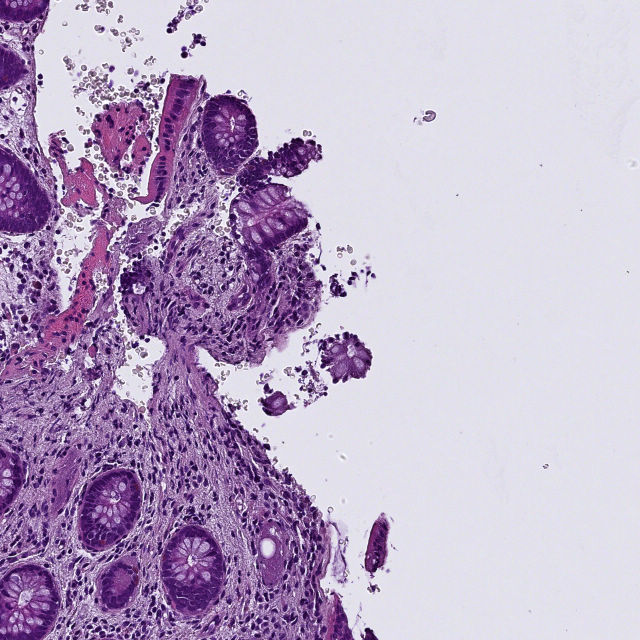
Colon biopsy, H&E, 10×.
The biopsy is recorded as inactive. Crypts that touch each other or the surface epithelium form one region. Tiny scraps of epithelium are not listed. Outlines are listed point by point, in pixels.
Epithelium makes up about 20% of the tissue, in 13 regions, 6 cut by the border.
Epithelium:
(0, 45) (1, 91) (15, 85) (25, 74) (26, 68) (22, 60) (15, 53)
(0, 19) (18, 23) (31, 21) (46, 11) (51, 0) (0, 0)
(193, 75) (176, 75) (166, 91) (158, 126) (156, 155) (151, 165) (147, 194) (144, 201) (153, 207) (160, 204) (172, 184) (180, 139) (201, 85)
(218, 96) (205, 108) (202, 141) (216, 168) (226, 173) (240, 170) (240, 189) (230, 206) (229, 220) (251, 278) (264, 293) (273, 286) (271, 251) (300, 233) (309, 222) (307, 210) (290, 194) (290, 188) (272, 182) (271, 177) (297, 176) (311, 160) (321, 158) (321, 148) (312, 140) (295, 138) (266, 158) (257, 157) (244, 165) (259, 143) (255, 117) (243, 101)
(0, 148) (0, 233) (37, 231) (50, 216) (49, 196) (23, 162)
(350, 333) (331, 338) (322, 345) (322, 363) (338, 382) (359, 379) (366, 375) (371, 366) (371, 351) (357, 336)
(0, 448) (0, 518) (18, 497) (26, 477) (25, 468) (19, 457)
(126, 469) (103, 474) (84, 495) (78, 514) (78, 530) (84, 545) (92, 550) (109, 548) (126, 536) (141, 512) (141, 486) (136, 476)
(41, 566) (18, 565) (0, 581) (0, 639) (43, 639) (59, 613) (60, 591) (51, 574)
(129, 559) (114, 562) (99, 577) (98, 592) (101, 602) (111, 611) (126, 607) (138, 590) (140, 572)
(187, 525) (165, 548) (161, 579) (177, 610) (195, 616) (206, 611) (218, 597) (227, 568) (212, 534) (199, 526)
(335, 593) (332, 596) (332, 606) (328, 613) (326, 639) (355, 639) (343, 605)
(386, 520) (380, 519) (374, 524) (367, 544) (365, 567) (372, 574) (385, 569) (389, 550) (389, 524)